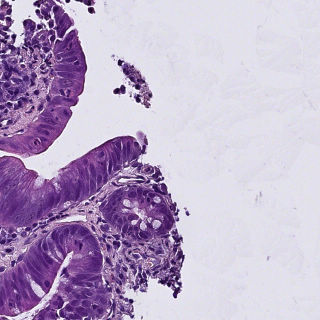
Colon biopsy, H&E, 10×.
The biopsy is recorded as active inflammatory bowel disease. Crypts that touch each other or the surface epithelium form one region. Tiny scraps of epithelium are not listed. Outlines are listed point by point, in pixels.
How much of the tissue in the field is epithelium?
About 55%.
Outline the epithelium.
53,0 35,0 32,4 40,21 22,23 54,53 53,81 36,120 22,133 0,138 0,220 9,226 23,227 52,211 71,208 144,153 135,138 121,136 94,148 52,178 42,178 24,164 24,158 44,153 62,134 85,87 88,66 78,33
92,232 76,223 58,226 43,236 16,267 0,275 0,319 10,319 37,306 50,293 59,274 64,278 54,301 70,319 102,316 110,297 102,278 102,250
102,205 108,223 136,242 162,237 173,225 171,209 163,194 156,189 130,185 117,190